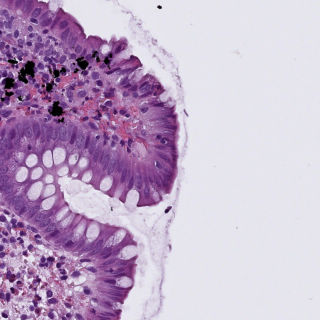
Colonic mucosa, H&E; the field is about 0.3 mm wide.
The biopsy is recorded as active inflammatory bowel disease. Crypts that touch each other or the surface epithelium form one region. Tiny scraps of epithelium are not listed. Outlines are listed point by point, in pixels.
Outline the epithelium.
(0, 0) (103, 71) (139, 114) (139, 143) (125, 150) (76, 122) (22, 117) (0, 125) (0, 199) (49, 245) (85, 265) (94, 287) (85, 319) (121, 319) (136, 281) (139, 244) (128, 229) (76, 211) (60, 180) (67, 177) (122, 203) (134, 199) (140, 208) (160, 203) (179, 168) (175, 106) (125, 40) (87, 34) (48, 1)
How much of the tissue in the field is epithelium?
About 50%.